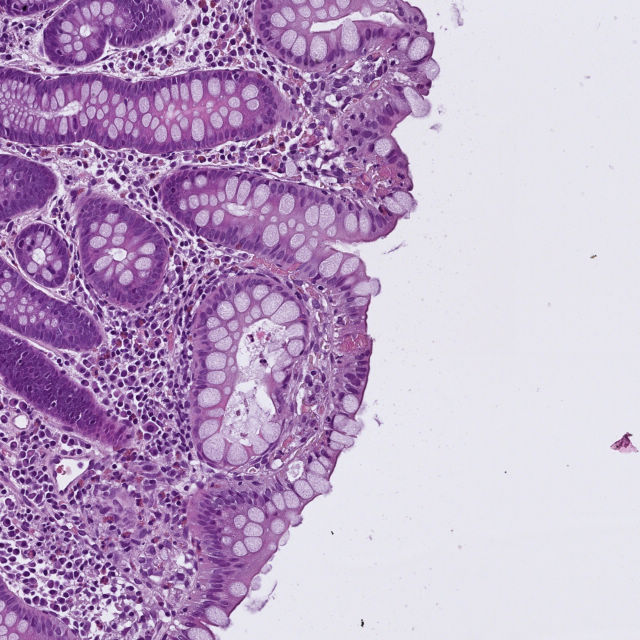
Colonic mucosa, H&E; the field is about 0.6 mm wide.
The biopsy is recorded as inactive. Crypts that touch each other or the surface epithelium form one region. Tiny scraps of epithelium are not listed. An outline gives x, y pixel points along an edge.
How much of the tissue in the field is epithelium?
About 55%.
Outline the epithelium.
0,68 0,138 33,146 91,141 149,155 208,150 270,132 289,111 275,85 251,71 191,70 130,82 98,72 45,79
0,6 11,16 27,17 50,10 67,0 0,0
43,43 52,62 80,68 95,62 107,47 132,48 158,38 179,19 162,0 76,0 51,21
408,0 258,0 254,11 267,49 300,69 384,60 385,78 337,129 338,141 356,147 376,175 368,199 340,199 235,168 182,169 162,183 163,206 195,234 324,288 337,315 338,349 317,438 262,479 211,483 193,497 195,585 176,624 157,639 217,639 212,628 229,626 289,528 319,495 311,479 330,478 346,447 347,427 364,405 374,344 368,333 372,280 358,255 336,245 386,237 416,203 410,164 393,132 429,94 439,67 435,37
0,154 0,222 43,207 58,186 54,173 44,165 16,155
36,223 18,234 14,250 23,271 36,283 53,289 61,286 67,277 71,256 56,230
86,194 75,212 87,279 119,306 132,309 144,304 160,287 169,260 166,241 151,223 103,193
0,330 0,376 11,391 101,445 119,450 132,442 129,429 40,351
0,256 1,325 58,350 85,352 101,343 100,326 89,314 38,290
257,274 216,288 194,320 191,434 199,458 222,471 260,463 280,447 288,394 311,340 303,301; excluding 291,308 292,317 279,325 288,331 299,331 281,344 280,358 261,380 274,407 276,437 260,450 242,444 244,455 238,459 232,457 233,444 226,439 216,455 210,445 223,432 228,404 242,374 237,354 244,333 260,322 272,320 284,308
0,575 0,639 79,639 57,619 26,605